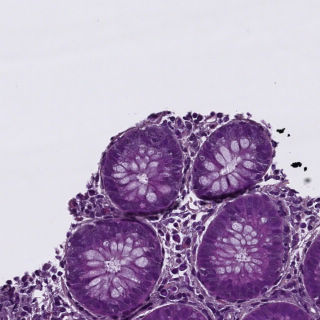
Colonic mucosa, H&E; the field is about 0.3 mm wide.
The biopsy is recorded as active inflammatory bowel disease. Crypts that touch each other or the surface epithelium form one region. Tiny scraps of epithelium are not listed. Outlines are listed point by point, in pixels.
Epithelium makes up about 55% of the tissue, in 6 regions, 3 cut by the border.
Epithelium:
155,126 130,129 102,163 102,184 122,211 148,219 165,213 177,199 184,164 172,133
252,122 232,122 217,130 204,144 192,171 191,188 199,198 215,204 234,201 209,226 197,263 204,286 228,302 262,294 277,280 284,262 285,223 277,208 264,197 243,196 263,179 273,157 266,132
140,220 105,220 81,228 70,239 65,254 69,288 96,314 113,317 135,309 160,275 164,257 159,239
319,235 305,258 303,269 306,288 319,305
143,319 206,319 192,308 179,305 162,307
244,319 311,319 299,308 286,303 267,304